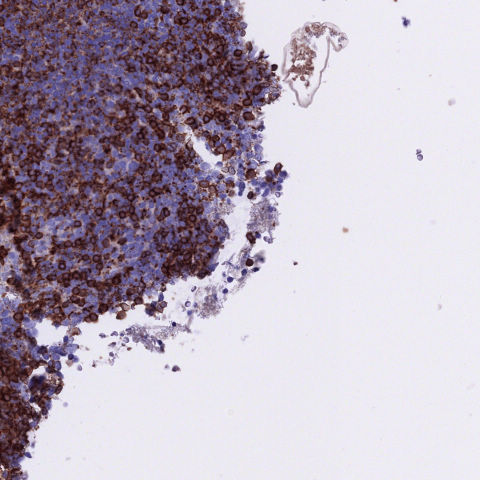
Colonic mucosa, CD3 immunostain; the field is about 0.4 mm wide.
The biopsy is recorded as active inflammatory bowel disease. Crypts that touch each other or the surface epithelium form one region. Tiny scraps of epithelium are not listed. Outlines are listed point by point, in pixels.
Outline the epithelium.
There is no epithelium in this field.